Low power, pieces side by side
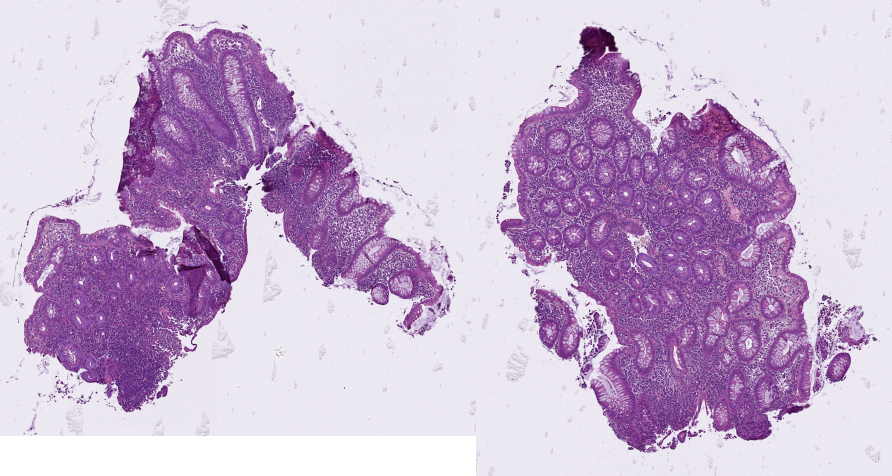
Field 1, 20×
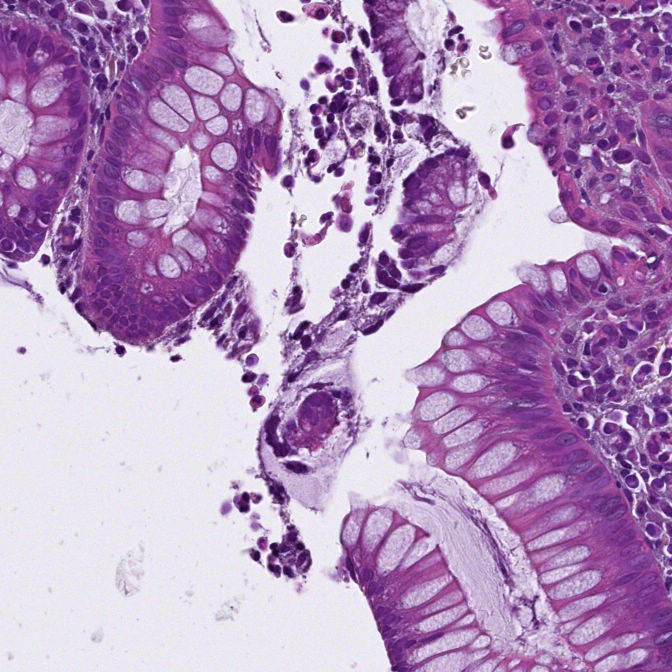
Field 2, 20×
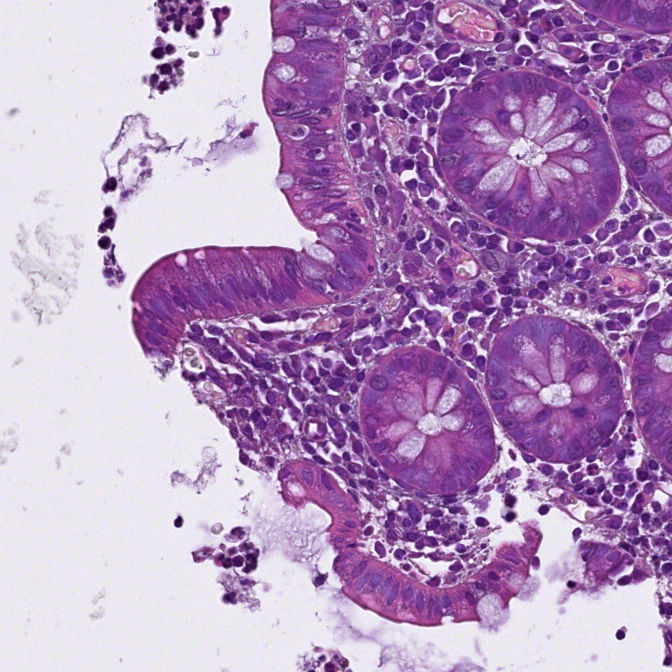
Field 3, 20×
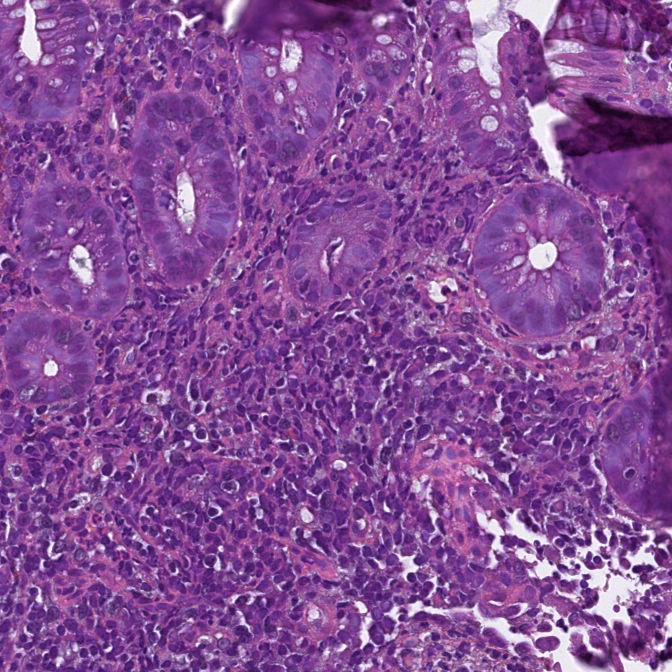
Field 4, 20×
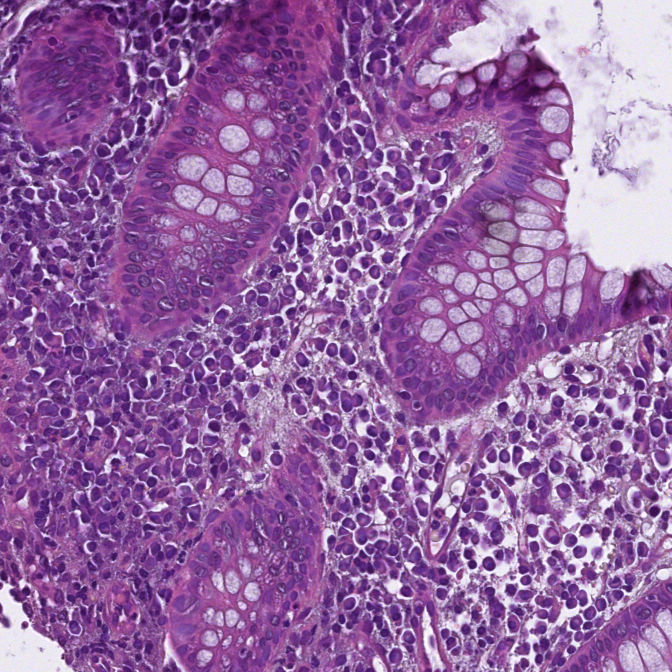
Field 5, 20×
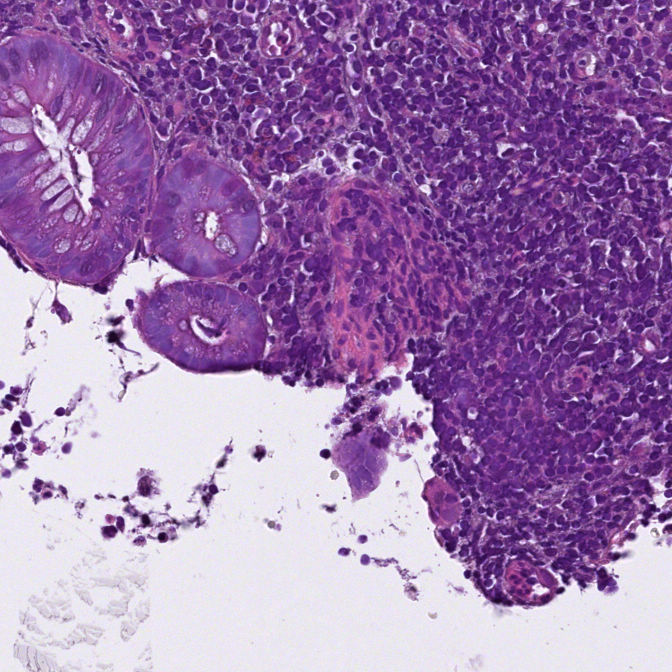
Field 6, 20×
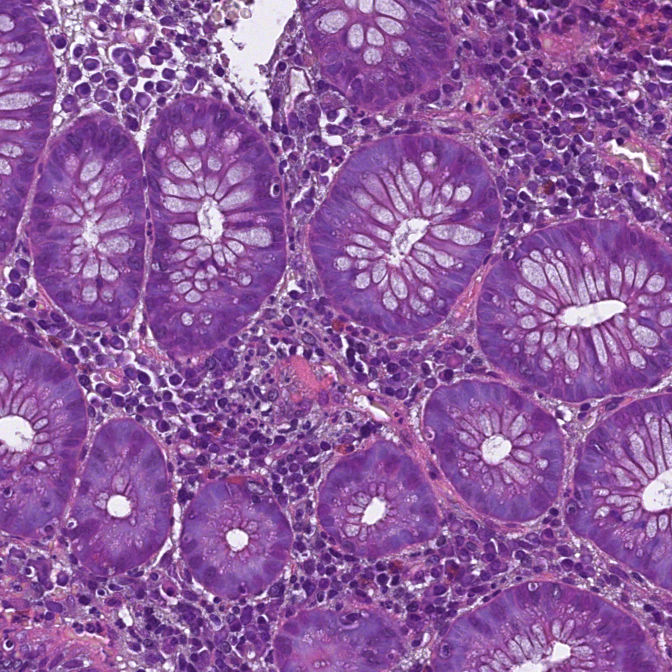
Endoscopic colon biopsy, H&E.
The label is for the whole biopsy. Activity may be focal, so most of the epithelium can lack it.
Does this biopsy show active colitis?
Inflammatory bowel disease, active.